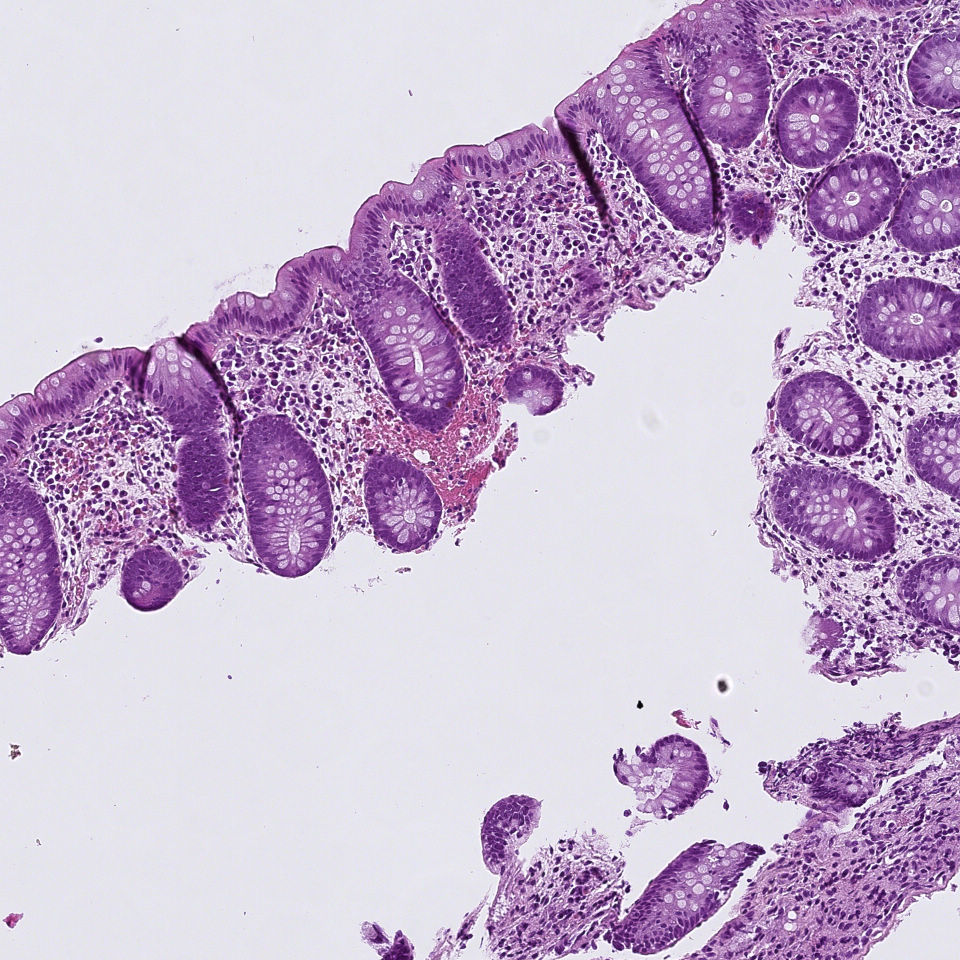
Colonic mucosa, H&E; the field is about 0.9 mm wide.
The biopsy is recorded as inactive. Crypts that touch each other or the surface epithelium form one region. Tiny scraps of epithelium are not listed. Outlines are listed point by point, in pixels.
Epithelium:
926,0 706,0 685,7 649,37 624,49 541,126 510,131 487,145 454,146 428,161 412,182 387,184 361,207 346,248 329,246 288,261 270,293 238,292 206,321 146,350 86,353 43,379 32,392 0,407 0,635 8,650 26,655 54,625 64,597 54,524 40,495 9,476 9,468 38,427 85,409 114,381 124,382 151,402 182,439 177,493 187,522 207,531 221,517 230,493 221,433 224,383 215,363 217,352 235,333 272,336 305,318 319,290 332,290 348,303 396,410 418,429 437,433 449,423 461,399 465,368 451,324 416,284 390,268 387,252 393,224 417,222 433,232 444,290 456,318 477,341 502,346 510,340 514,315 476,233 458,210 467,181 500,180 537,164 559,162 591,187 594,171 584,137 599,134 675,227 692,235 710,230 717,221 721,188 705,138 739,150 760,132 771,94 770,69 761,51 764,28 782,19 835,17 855,10 893,14
835,78 801,81 778,107 775,139 783,156 796,166 812,169 836,158 855,135 858,101
959,30 924,42 908,64 909,87 914,97 927,106 959,108
739,192 731,198 731,226 736,233 756,243 771,234 775,225 772,205 758,193
807,196 811,222 835,242 860,240 892,211 891,233 904,247 929,254 959,245 958,166 920,175 900,197 902,182 894,162 877,153 829,168
507,377 504,383 507,399 514,404 524,404 535,416 543,416 554,411 563,400 563,383 549,369 537,365 519,365
583,268 576,274 575,278 578,293 586,299 591,299 600,292 603,282 597,272 590,268
789,382 778,399 777,416 794,442 818,454 842,458 858,452 870,441 870,412 843,378 815,370
863,296 858,307 863,341 884,357 927,362 959,350 959,293 919,277 901,276 878,282
266,414 250,424 241,446 248,530 261,561 293,579 325,555 334,506 311,446 289,421
376,456 364,473 369,521 377,536 404,553 419,550 437,533 443,515 441,497 421,470 394,455
777,475 771,488 773,513 789,533 861,562 881,557 894,546 894,510 871,484 808,465 794,465
923,417 908,429 906,458 919,478 959,499 959,414
145,547 137,551 123,568 121,592 131,606 141,612 163,608 177,595 183,584 183,573 170,554 160,548
832,605 828,605 822,611 816,610 809,619 808,627 814,633 810,646 812,653 818,650 830,653 843,646 845,632 840,622 834,619 835,610
926,559 908,572 899,587 899,596 917,619 959,635 959,559
678,734 658,740 646,751 638,748 634,752 636,762 629,762 624,752 614,761 617,778 630,787 639,786 653,771 671,773 669,784 648,805 651,813 664,818 679,815 692,806 710,780 704,752 697,744
811,770 806,779 808,790 814,799 829,810 841,813 856,808 866,801 863,783 845,766 825,758
533,798 527,795 509,796 499,801 485,816 481,839 485,861 490,867 510,862 514,838 528,834 538,822 539,806
761,849 705,840 684,851 633,904 615,930 615,947 647,955 672,947 720,907 721,894 737,885
Epithelium makes up about 45% of the tissue, in 20 regions, 6 cut by the border.